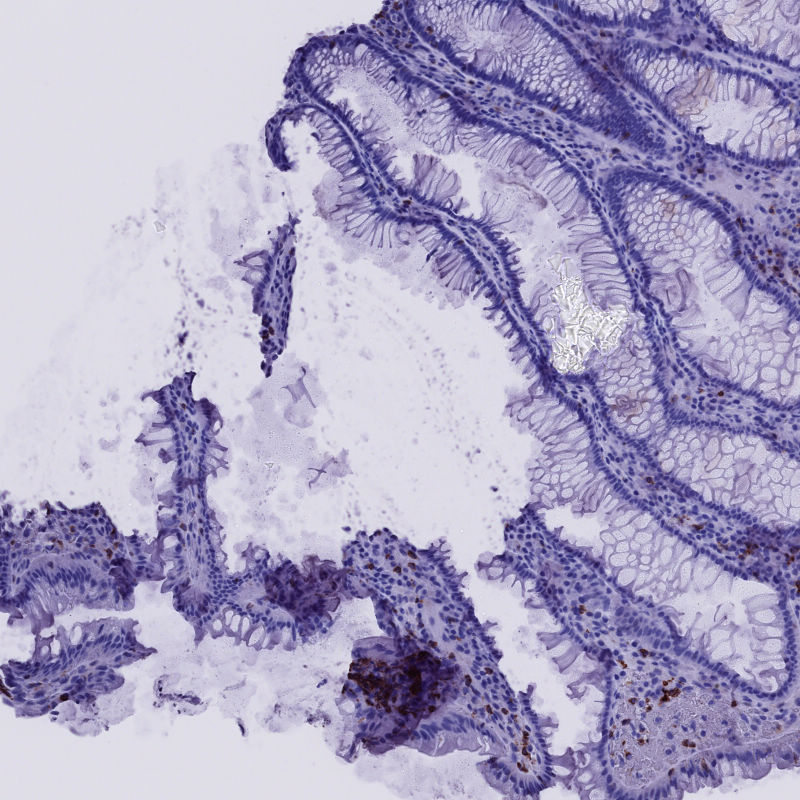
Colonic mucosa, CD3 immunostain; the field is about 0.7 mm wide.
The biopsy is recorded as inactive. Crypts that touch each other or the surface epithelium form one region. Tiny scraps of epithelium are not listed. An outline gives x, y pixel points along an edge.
Epithelium:
(301, 47) (286, 78) (315, 103) (274, 119) (270, 153) (297, 169) (287, 125) (307, 126) (329, 169) (316, 210) (343, 247) (386, 266) (417, 251) (448, 302) (483, 301) (526, 382) (505, 409) (537, 446) (524, 508) (536, 528) (616, 591) (618, 636) (765, 702) (789, 696) (799, 644) (782, 576) (730, 563) (635, 494) (558, 383) (586, 386) (610, 433) (657, 477) (757, 540) (799, 537) (799, 436) (702, 417) (679, 401) (624, 249) (582, 173) (548, 142) (467, 110) (364, 35); excluding (766, 589) (764, 593) (756, 593) (742, 599) (741, 603) (745, 612) (745, 620) (742, 623) (737, 623) (735, 620) (735, 604) (733, 602) (718, 605) (712, 617) (706, 623) (702, 622) (703, 614) (699, 611) (693, 617) (690, 617) (683, 608) (678, 608) (676, 605) (677, 601) (686, 595) (711, 595) (716, 588) (723, 589) (730, 595) (734, 595) (735, 587) (739, 583) (755, 583); excluding (547, 514) (555, 509) (567, 507) (578, 517) (594, 517) (600, 527) (596, 540) (580, 542) (567, 534) (563, 525) (551, 526) (547, 521); excluding (548, 259) (556, 257) (562, 263) (571, 262) (573, 264) (579, 278) (581, 292) (585, 304) (585, 312) (590, 312) (592, 315) (594, 315) (596, 312) (601, 313) (595, 323) (591, 322) (589, 323) (589, 326) (585, 326) (585, 322) (588, 321) (587, 316) (583, 316) (578, 320) (570, 317) (568, 321) (563, 317) (563, 311) (565, 310) (567, 312) (568, 309) (561, 294) (561, 284) (557, 274) (557, 269) (553, 265) (546, 263); excluding (547, 210) (555, 222) (561, 238) (551, 247) (537, 247) (531, 259) (531, 264) (528, 266) (524, 263) (520, 253) (526, 246) (527, 239) (533, 233) (535, 214) (539, 211); excluding (443, 157) (457, 155) (462, 152) (477, 161) (476, 166) (483, 173) (480, 180) (481, 191) (478, 194) (480, 209) (477, 214) (471, 209) (471, 203) (462, 193) (463, 182) (459, 175) (445, 165); excluding (351, 136) (354, 136) (369, 154) (384, 180) (400, 194) (411, 198) (425, 207) (446, 213) (463, 224) (471, 225) (485, 236) (498, 252) (504, 273) (509, 282) (512, 298) (535, 332) (539, 341) (538, 346) (530, 340) (514, 317) (504, 297) (481, 262) (465, 243) (445, 226) (439, 218) (400, 215) (382, 204) (360, 154) (350, 138)
(405, 0) (418, 35) (464, 73) (615, 144) (655, 157) (668, 153) (663, 137) (570, 39) (520, 1)
(530, 0) (597, 28) (653, 33) (672, 17) (671, 0)
(583, 38) (591, 54) (701, 148) (770, 171) (799, 166) (799, 107) (760, 74) (628, 35)
(684, 0) (716, 43) (799, 74) (799, 0)
(277, 241) (270, 247) (249, 247) (235, 259) (228, 252) (224, 256) (232, 267) (232, 276) (247, 288) (255, 313) (261, 313) (280, 248)
(612, 170) (609, 215) (679, 356) (711, 386) (799, 413) (799, 306) (756, 271) (735, 222) (667, 175)
(0, 540) (0, 611) (32, 637) (27, 659) (6, 658) (12, 671) (22, 678) (50, 678) (90, 661) (121, 670) (156, 656) (157, 648) (140, 640) (139, 627) (131, 619) (108, 616) (69, 625) (62, 622) (63, 617) (82, 611) (127, 611) (134, 607) (139, 587) (169, 595) (196, 643) (206, 637) (226, 638) (254, 653) (295, 653) (330, 638) (347, 611) (363, 602) (365, 613) (375, 618) (379, 629) (352, 643) (349, 651) (354, 661) (393, 661) (403, 651) (390, 603) (356, 571) (341, 571) (317, 557) (298, 567) (282, 552) (255, 542) (239, 542) (228, 548) (227, 517) (209, 493) (213, 484) (231, 472) (232, 453) (222, 437) (225, 418) (206, 399) (195, 405) (201, 433) (194, 473) (204, 534) (204, 557) (196, 577) (190, 570) (185, 541) (189, 515) (184, 442) (172, 405) (161, 390) (148, 391) (141, 398) (144, 403) (151, 402) (155, 410) (145, 419) (137, 441) (149, 459) (168, 470) (168, 479) (156, 495) (155, 531) (152, 534) (134, 528) (125, 536) (131, 570) (118, 568) (104, 573) (68, 556) (44, 557) (33, 564) (14, 592) (12, 554)
(334, 699) (340, 717) (337, 740) (349, 762) (356, 760) (361, 749) (373, 755) (384, 755) (400, 747) (429, 756) (468, 752) (478, 758) (474, 764) (486, 784) (503, 799) (543, 799) (548, 790) (556, 788) (578, 799) (683, 799) (707, 789) (730, 790) (737, 784) (759, 781) (775, 770) (799, 766) (799, 731) (773, 742) (702, 752) (649, 785) (623, 782) (611, 768) (607, 754) (615, 691) (614, 663) (607, 650) (585, 641) (568, 622) (549, 583) (509, 552) (483, 554) (476, 569) (483, 580) (513, 590) (521, 599) (530, 622) (543, 626) (536, 631) (536, 638) (565, 680) (568, 697) (577, 705) (588, 705) (584, 715) (593, 720) (593, 727) (574, 746) (557, 750) (554, 741) (560, 722) (555, 714) (540, 710) (544, 701) (534, 683) (517, 690) (521, 711) (533, 728) (542, 755) (542, 765) (534, 774) (522, 773) (513, 766) (503, 738) (470, 714) (450, 710) (420, 726) (398, 726) (368, 704) (363, 691) (347, 678) (340, 680)
(432, 543) (421, 551) (423, 556) (436, 566) (442, 582) (490, 655) (496, 659) (501, 658) (503, 651) (497, 638) (500, 625) (498, 621) (490, 616) (482, 618) (477, 615) (475, 601) (466, 593) (470, 579) (468, 575) (455, 566) (447, 543) (440, 540)
Epithelium makes up about 60% of the tissue, in 10 regions, 8 cut by the border.